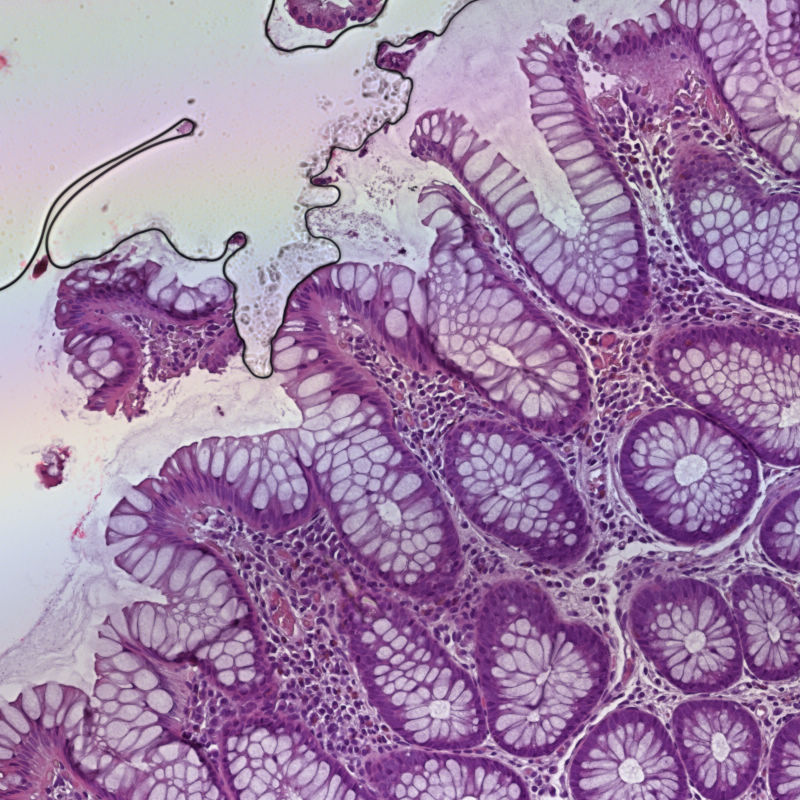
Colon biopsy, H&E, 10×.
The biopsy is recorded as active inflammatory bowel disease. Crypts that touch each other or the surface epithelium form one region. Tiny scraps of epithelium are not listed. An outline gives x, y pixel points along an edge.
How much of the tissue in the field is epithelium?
About 55%.
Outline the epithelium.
287,6 298,24 331,33 364,21 382,0 347,0 345,5 323,0 287,0
799,0 764,0 764,32 735,0 666,0 646,23 630,20 603,32 579,15 559,40 529,42 519,64 531,90 531,119 578,203 581,218 573,235 543,213 526,179 502,155 473,169 490,144 462,115 438,108 420,116 408,139 410,154 454,176 502,230 517,263 563,311 593,326 632,326 652,300 645,230 635,194 588,105 579,54 655,90 696,66 742,138 774,169 799,180
454,187 432,184 418,198 438,201 426,224 448,215 421,275 338,258 288,296 269,364 299,425 183,446 110,513 105,539 125,545 116,565 165,601 124,607 120,627 106,619 115,649 95,655 86,690 49,681 6,704 0,799 43,799 53,761 100,799 531,799 511,768 453,752 491,735 511,755 548,756 605,692 607,643 565,620 539,585 505,580 484,597 480,687 401,604 362,583 339,592 337,627 367,697 407,745 365,764 377,797 277,711 247,588 192,537 207,508 272,534 325,509 351,555 389,587 430,603 455,588 464,559 446,499 375,382 340,349 345,322 533,430 560,435 585,417 593,389 581,352 501,267; excluding 189,669 197,669 214,686 243,707 240,715 228,722 218,735 223,779 202,748 182,735 181,717
683,148 671,191 698,261 728,289 799,315 799,194 768,194 729,157
229,278 211,277 196,286 176,278 165,282 158,263 131,265 114,258 76,268 64,279 54,320 68,371 86,393 87,411 114,416 141,371 138,343 117,314 137,312 195,325 228,312 236,290
236,329 230,330 210,353 201,358 201,365 212,373 226,368 240,355 246,344
799,336 712,325 657,342 656,373 690,408 643,417 619,464 625,490 655,530 688,546 716,544 752,509 760,462 799,466
449,432 443,476 478,529 541,564 563,568 585,554 592,538 587,510 555,456 537,439 488,419 468,420
799,489 772,509 759,536 768,557 791,573 799,572
790,589 767,574 747,573 734,582 728,603 697,579 658,578 631,600 630,631 658,673 685,693 723,691 744,664 759,678 782,683 799,675 799,603
764,740 751,714 731,700 684,702 673,714 673,738 651,714 616,710 584,739 569,784 574,799 687,799 689,775 705,797 734,799 758,772
799,717 788,723 774,740 769,765 769,787 774,799 799,799